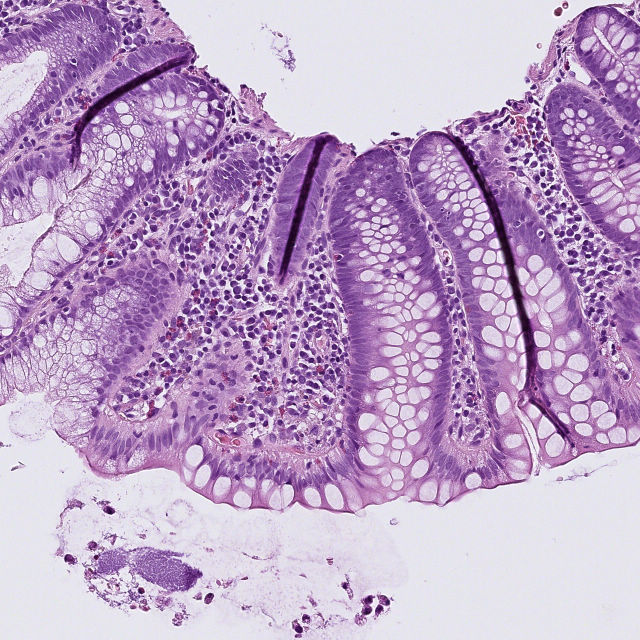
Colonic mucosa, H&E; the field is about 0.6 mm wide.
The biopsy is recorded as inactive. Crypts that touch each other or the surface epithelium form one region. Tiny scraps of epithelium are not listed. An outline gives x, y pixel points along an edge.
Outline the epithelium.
0,177 0,229 53,214 44,234 65,235 79,249 71,261 32,255 16,286 0,268 0,307 9,317 0,324 0,406 17,392 44,392 54,407 50,428 97,477 163,468 217,505 234,507 243,492 250,509 266,510 289,486 293,506 351,513 401,497 445,506 522,482 535,465 524,418 539,459 554,468 639,442 639,288 613,298 633,364 631,382 617,386 573,278 507,175 497,140 474,153 453,134 432,131 409,159 417,195 457,268 493,426 478,451 450,438 449,299 394,152 362,154 334,189 328,224 350,349 345,436 308,462 232,450 212,437 248,371 232,339 214,345 148,418 126,421 110,410 120,379 142,361 177,303 164,264 102,277 21,331 137,197 219,137 224,101 208,82 181,72 192,58 187,44 158,41 133,52 106,76 65,144
106,12 81,3 69,3 43,13 36,21 0,42 0,71 5,65 23,62 33,52 50,54 47,74 29,101 0,126 0,168 18,141 74,87 101,71 113,57 120,27
559,86 546,101 546,124 566,183 607,239 639,254 639,146 586,90
594,6 578,19 574,51 618,114 639,130 639,25 613,7
257,149 250,145 242,146 227,160 213,168 201,194 207,203 227,205 242,195 249,186 259,162 260,155
331,135 320,135 306,143 291,161 277,190 269,271 279,281 293,278 304,258 317,204 340,148
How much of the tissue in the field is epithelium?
About 60%.